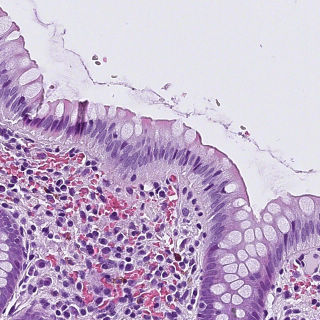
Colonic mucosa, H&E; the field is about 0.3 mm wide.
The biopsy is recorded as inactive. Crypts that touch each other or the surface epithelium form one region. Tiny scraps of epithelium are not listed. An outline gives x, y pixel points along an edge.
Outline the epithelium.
1,33 0,112 27,131 94,151 124,179 151,168 176,170 206,198 208,232 196,319 262,319 284,259 319,243 319,198 310,212 299,196 275,199 257,217 235,163 200,135 188,140 187,131 176,134 171,121 137,120 128,109 112,113 106,107 93,117 86,100 50,100 40,77 21,83 35,63 26,51 8,56 9,33
0,208 0,317 12,299 25,259 20,229
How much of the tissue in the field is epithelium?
About 40%.